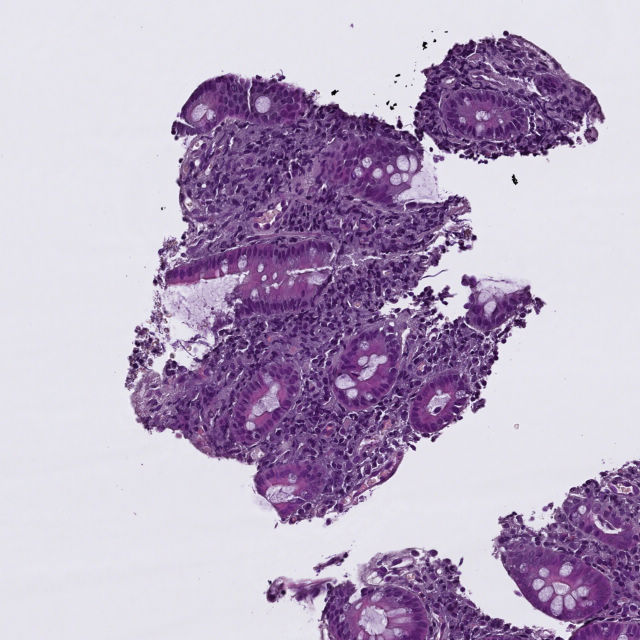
Colonic mucosa, H&E; the field is about 0.6 mm wide.
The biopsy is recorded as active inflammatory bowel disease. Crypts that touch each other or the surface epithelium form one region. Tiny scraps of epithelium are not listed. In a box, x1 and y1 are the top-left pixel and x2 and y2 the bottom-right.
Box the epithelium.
x1=171 y1=74 x2=305 y2=136
x1=444 y1=90 x2=528 y2=141
x1=534 y1=73 x2=567 y2=100
x1=165 y1=239 x2=337 y2=317
x1=316 y1=140 x2=424 y2=210
x1=231 y1=360 x2=301 y2=446
x1=327 y1=326 x2=402 y2=411
x1=410 y1=371 x2=471 y2=434
x1=465 y1=279 x2=531 y2=330
x1=254 y1=461 x2=328 y2=520
x1=562 y1=497 x2=632 y2=548
x1=322 y1=581 x2=430 y2=639
x1=503 y1=541 x2=611 y2=622
x1=570 y1=622 x2=639 y2=639
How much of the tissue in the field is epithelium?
About 30%.